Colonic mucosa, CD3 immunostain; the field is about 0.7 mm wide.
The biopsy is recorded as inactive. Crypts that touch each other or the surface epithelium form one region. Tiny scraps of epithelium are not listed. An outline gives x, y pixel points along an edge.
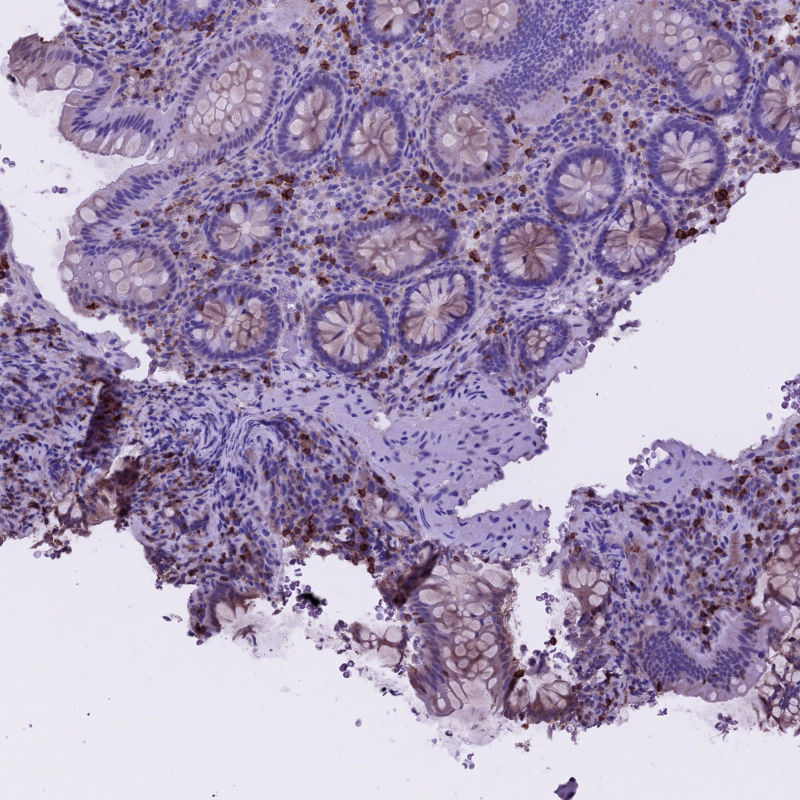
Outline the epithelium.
(292, 33) (257, 30) (218, 48) (165, 114) (136, 107) (110, 109) (116, 79) (94, 56) (36, 35) (22, 37) (12, 46) (9, 67) (21, 84) (34, 80) (39, 91) (67, 93) (58, 124) (64, 138) (91, 154) (146, 159) (94, 192) (75, 211) (69, 226) (72, 238) (58, 268) (62, 289) (75, 312) (143, 313) (173, 296) (179, 272) (165, 248) (115, 232) (178, 184) (222, 163) (261, 134) (299, 56) (300, 45)
(73, 0) (78, 5) (93, 13) (104, 15) (112, 15) (117, 12) (123, 11) (130, 5) (132, 0)
(170, 18) (182, 30) (192, 31) (210, 20) (224, 0) (168, 0)
(326, 75) (306, 79) (290, 102) (277, 134) (277, 150) (285, 162) (312, 161) (341, 128) (344, 92)
(389, 91) (364, 98) (346, 126) (339, 161) (345, 174) (355, 180) (374, 181) (394, 171) (402, 160) (408, 119) (402, 102)
(362, 29) (370, 40) (380, 45) (404, 42) (422, 21) (425, 3) (423, 0) (365, 0)
(427, 148) (450, 182) (488, 182) (512, 162) (513, 122) (548, 118) (613, 62) (629, 61) (662, 78) (688, 107) (723, 117) (744, 100) (751, 60) (690, 0) (449, 0) (445, 43) (485, 74) (434, 108)
(664, 119) (652, 130) (644, 149) (651, 180) (674, 198) (708, 193) (725, 175) (726, 145) (716, 132) (697, 123)
(787, 53) (763, 73) (750, 123) (781, 157) (799, 162) (799, 53)
(0, 202) (0, 254) (4, 251) (12, 236) (10, 217) (6, 208)
(267, 191) (245, 191) (216, 209) (204, 235) (217, 256) (242, 264) (270, 249) (284, 235) (285, 210)
(461, 234) (444, 211) (414, 205) (353, 222) (338, 234) (337, 253) (358, 277) (394, 283) (454, 253)
(509, 220) (496, 234) (491, 262) (499, 279) (524, 289) (543, 289) (560, 281) (574, 261) (574, 243) (568, 233) (537, 215)
(569, 153) (546, 183) (550, 211) (572, 225) (586, 225) (614, 211) (595, 242) (595, 264) (614, 280) (643, 275) (669, 249) (674, 224) (668, 211) (646, 194) (627, 194) (625, 169) (613, 152) (589, 147)
(278, 300) (249, 284) (219, 285) (200, 294) (188, 307) (182, 334) (190, 347) (210, 362) (261, 357) (279, 341) (282, 332)
(369, 293) (326, 297) (309, 317) (306, 336) (312, 349) (338, 373) (354, 375) (370, 369) (388, 350) (389, 316) (380, 299)
(461, 267) (427, 274) (411, 282) (400, 305) (397, 335) (412, 358) (453, 343) (474, 315) (478, 299) (476, 284)
(567, 321) (555, 316) (544, 317) (518, 333) (514, 341) (522, 365) (530, 370) (543, 369) (572, 343) (574, 335)
(116, 481) (113, 478) (102, 478) (85, 489) (67, 491) (54, 510) (59, 535) (70, 532) (89, 538) (93, 527) (114, 521) (120, 499)
(360, 489) (359, 500) (388, 529) (406, 537) (416, 537) (422, 531) (415, 508) (395, 491) (375, 483)
(225, 582) (213, 589) (207, 602) (210, 624) (219, 632) (238, 620) (249, 607) (247, 596) (234, 585)
(352, 627) (355, 642) (367, 653) (375, 652) (389, 665) (404, 660) (409, 636) (403, 626) (388, 628) (383, 633) (377, 633) (361, 623)
(412, 569) (409, 598) (425, 659) (409, 683) (430, 714) (453, 717) (469, 703) (485, 716) (497, 710) (531, 723) (568, 714) (571, 684) (554, 671) (522, 670) (503, 613) (512, 590) (505, 573) (486, 571) (454, 545)
(577, 551) (561, 564) (560, 578) (563, 588) (578, 602) (584, 621) (591, 623) (608, 613) (613, 580) (598, 558)
(799, 519) (766, 558) (760, 603) (727, 622) (713, 653) (698, 656) (663, 630) (646, 637) (640, 660) (655, 687) (708, 703) (744, 698) (773, 724) (799, 727)
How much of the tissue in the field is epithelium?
About 40%.